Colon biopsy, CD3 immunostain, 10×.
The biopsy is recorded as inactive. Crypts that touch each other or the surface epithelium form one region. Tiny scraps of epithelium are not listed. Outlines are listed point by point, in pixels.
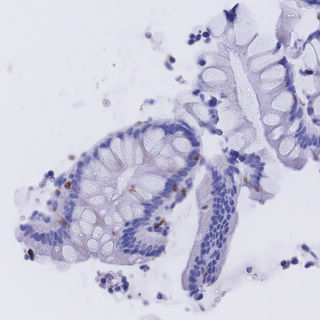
Epithelium:
(319, 29) (294, 41) (285, 9) (272, 48) (254, 54) (247, 45) (236, 49) (257, 103) (264, 148) (250, 150) (258, 132) (245, 114) (232, 63) (215, 61) (197, 76) (192, 99) (182, 106) (195, 127) (184, 120) (167, 120) (111, 134) (76, 164) (63, 187) (57, 217) (48, 224) (22, 224) (20, 239) (37, 254) (65, 264) (94, 259) (132, 267) (157, 260) (167, 252) (167, 243) (153, 236) (148, 226) (169, 199) (182, 193) (185, 179) (199, 171) (202, 145) (196, 130) (220, 137) (225, 147) (216, 163) (206, 162) (195, 193) (195, 239) (180, 285) (192, 301) (204, 301) (226, 265) (239, 224) (242, 189) (252, 202) (264, 205) (275, 197) (267, 188) (273, 160) (292, 171) (301, 171) (310, 159) (319, 165)
Epithelium makes up about 70% of the tissue, in 1 region, 1 cut by the border.